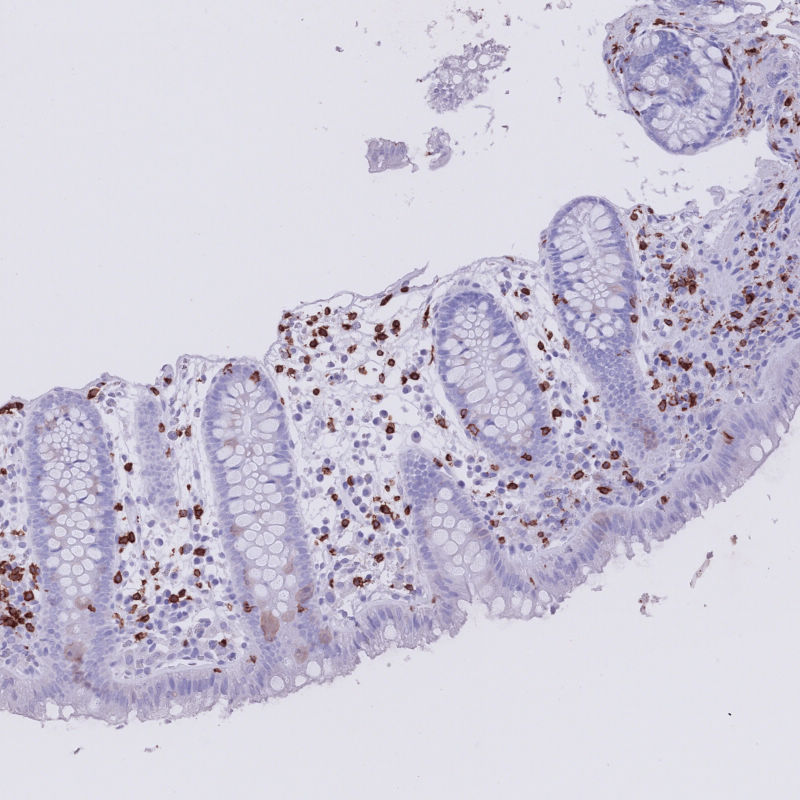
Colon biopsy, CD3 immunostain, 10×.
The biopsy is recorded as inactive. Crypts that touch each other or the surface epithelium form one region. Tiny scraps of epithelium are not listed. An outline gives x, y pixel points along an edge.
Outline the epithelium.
433,126 427,132 425,149 430,159 428,164 432,170 436,171 447,165 447,160 451,159 454,151 450,145 451,138 440,127
506,47 490,39 477,45 468,43 460,54 445,57 427,76 431,80 427,95 432,108 440,114 455,112 483,94 488,82 484,73 500,67
658,28 620,63 625,103 663,151 694,156 711,147 734,119 740,68 706,37
652,0 661,10 677,11 686,16 704,18 712,13 718,14 729,9 738,14 743,12 750,3 748,0
364,141 364,157 370,174 404,168 414,159 413,155 409,155 409,146 403,140 372,137
579,196 555,214 540,243 558,329 626,451 641,464 655,463 673,440 637,354 639,271 631,235 609,200
799,343 769,370 767,397 738,399 724,412 716,448 648,506 597,512 575,537 526,568 507,556 438,458 418,447 403,452 399,472 430,597 423,607 378,602 343,628 334,628 318,603 285,403 259,365 231,363 205,396 200,433 251,652 237,670 182,668 138,682 117,675 121,505 114,447 87,390 49,391 36,399 24,436 26,523 42,601 36,650 42,673 27,680 0,666 0,712 46,721 49,703 60,721 69,708 73,719 118,726 132,714 140,722 169,718 176,708 184,718 222,703 233,712 345,677 362,663 361,652 374,660 392,648 414,650 456,636 468,621 467,605 491,611 501,602 501,620 542,619 603,573 621,548 631,558 635,543 648,550 669,540 765,465 799,407
446,297 435,315 435,368 467,436 508,469 554,458 547,384 507,309 482,289
146,395 136,405 135,451 141,463 139,473 148,504 160,516 172,518 179,507 175,454 165,437 163,409 157,399
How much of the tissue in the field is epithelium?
About 50%.